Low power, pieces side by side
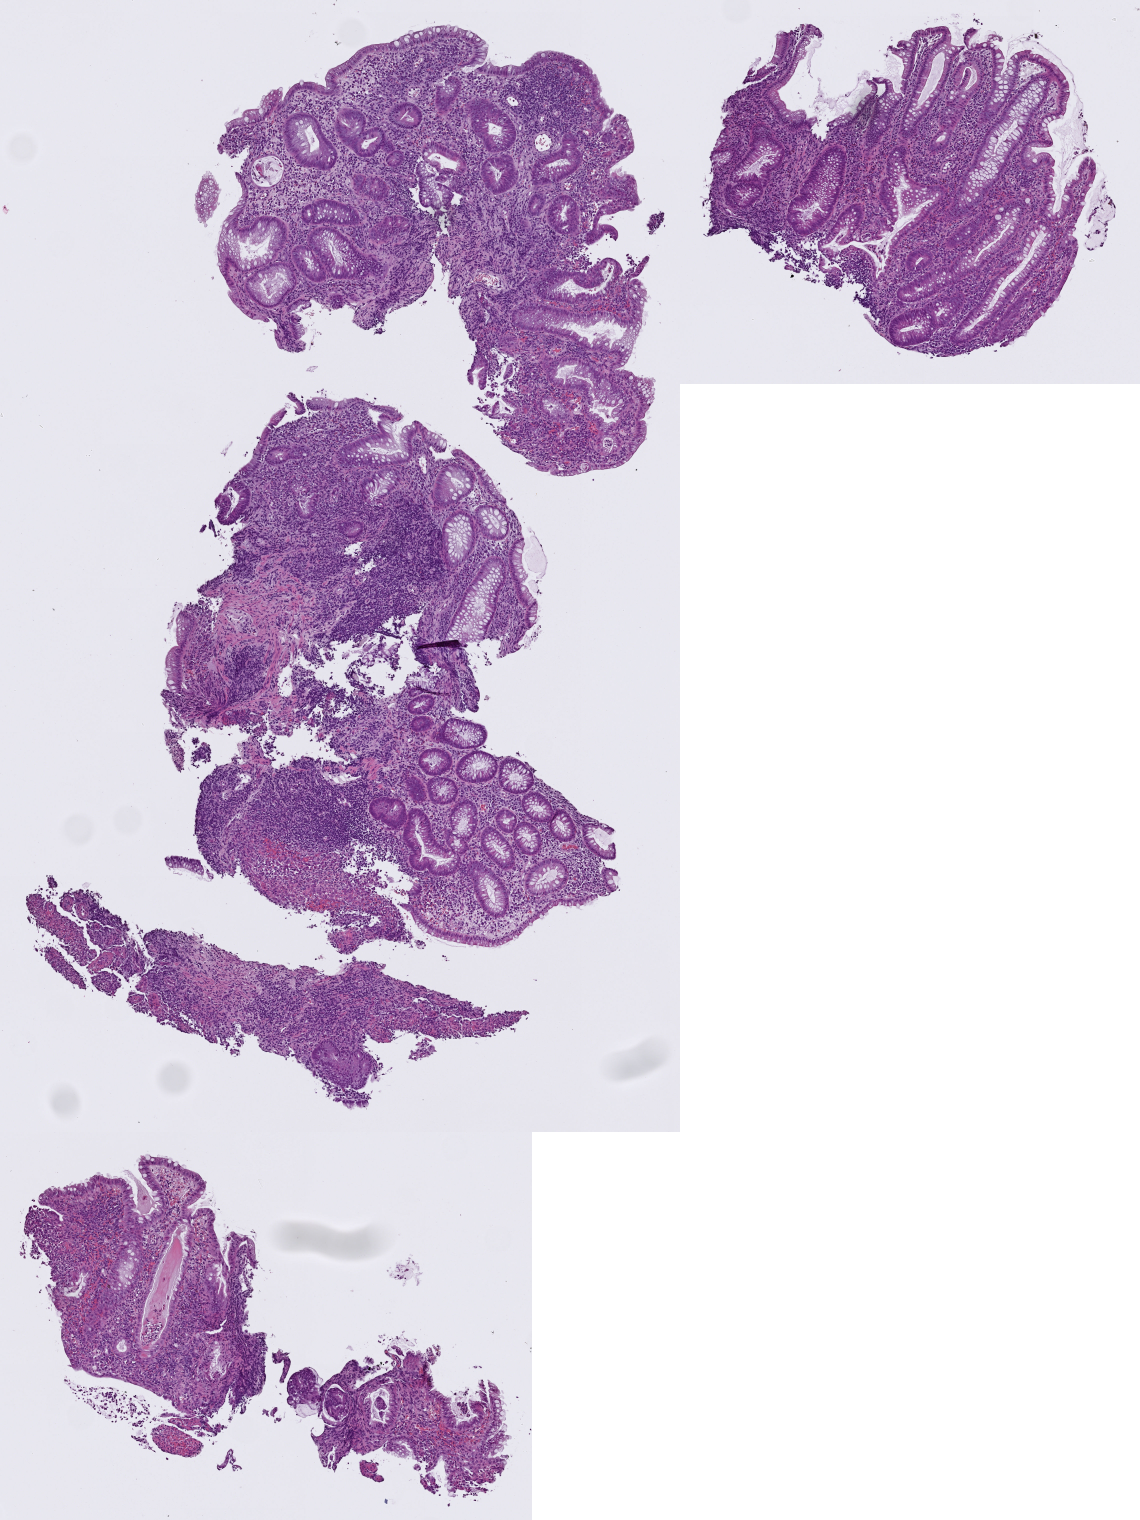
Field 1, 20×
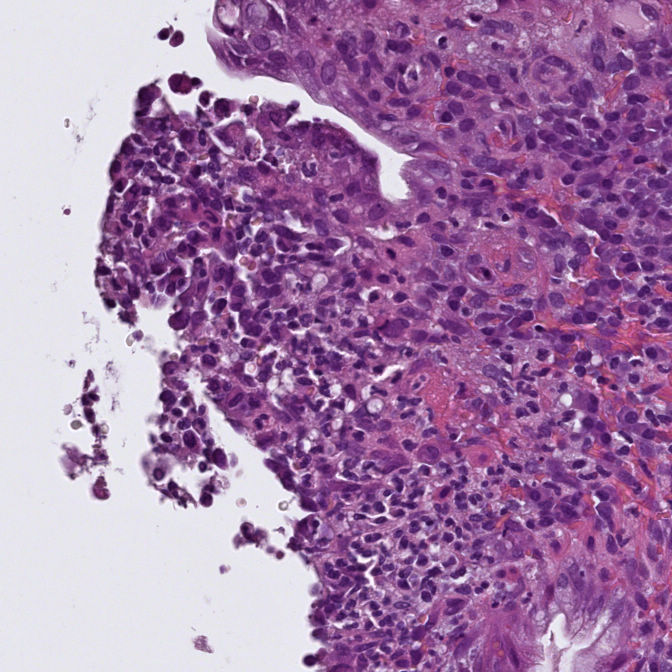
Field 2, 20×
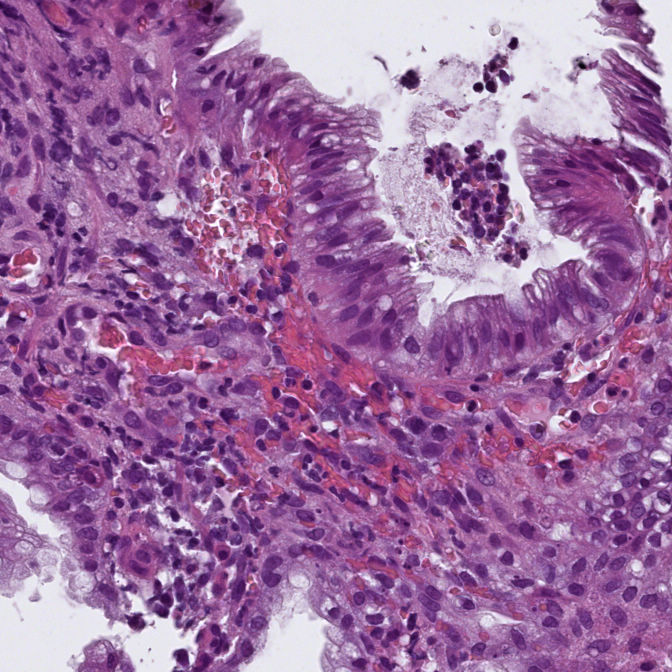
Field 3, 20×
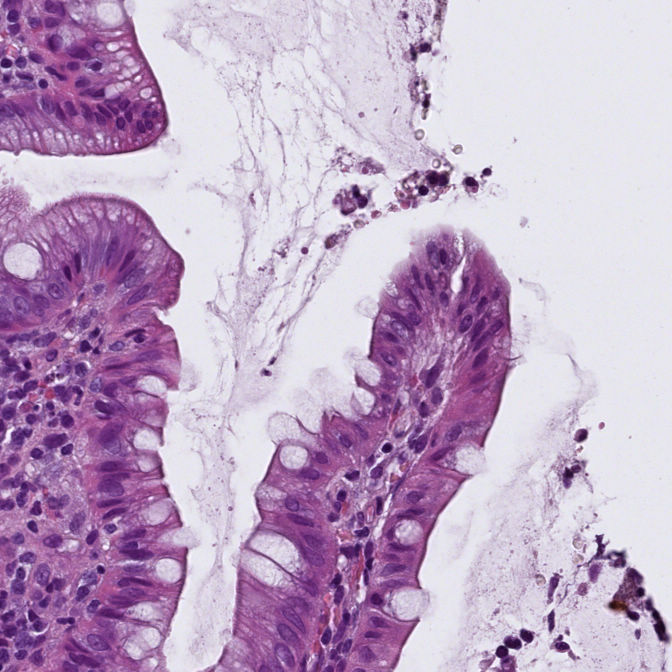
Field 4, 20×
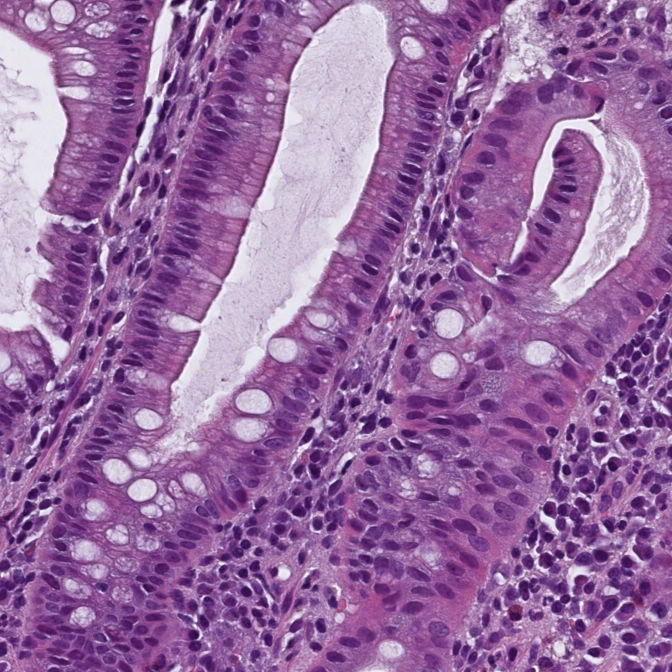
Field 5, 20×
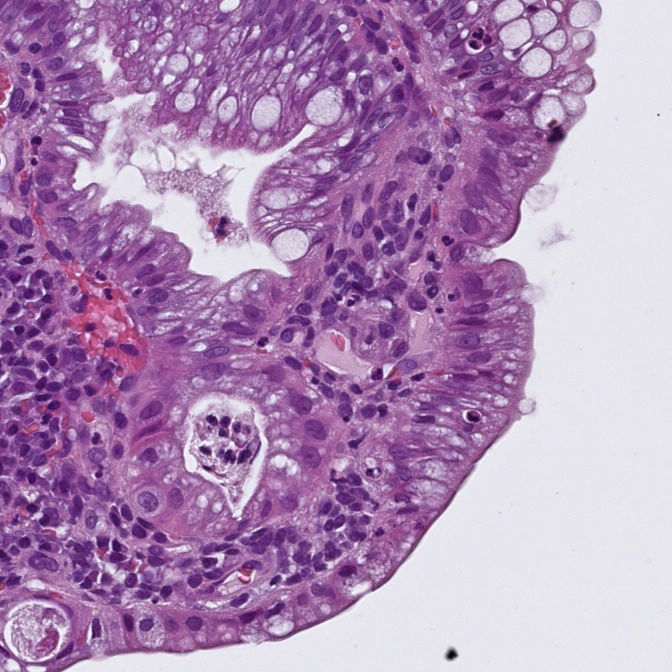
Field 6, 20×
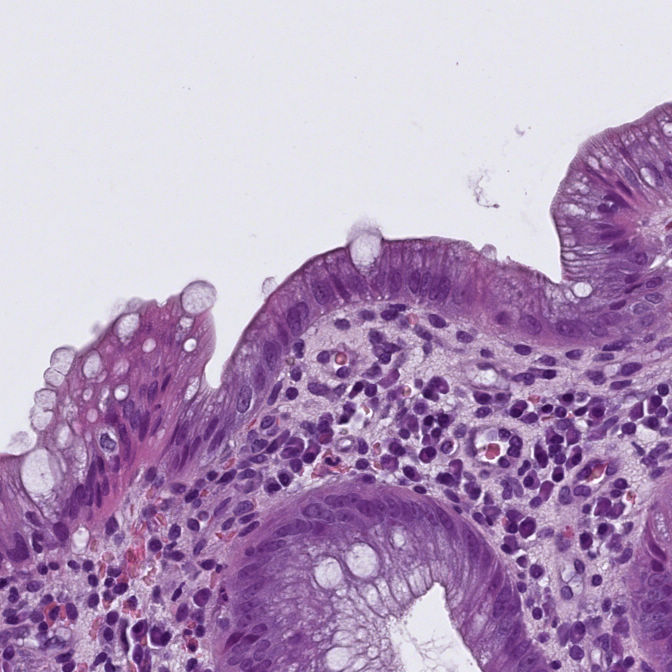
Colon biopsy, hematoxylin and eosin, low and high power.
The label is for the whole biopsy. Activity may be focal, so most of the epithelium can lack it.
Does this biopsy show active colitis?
Inflammatory bowel disease, active.